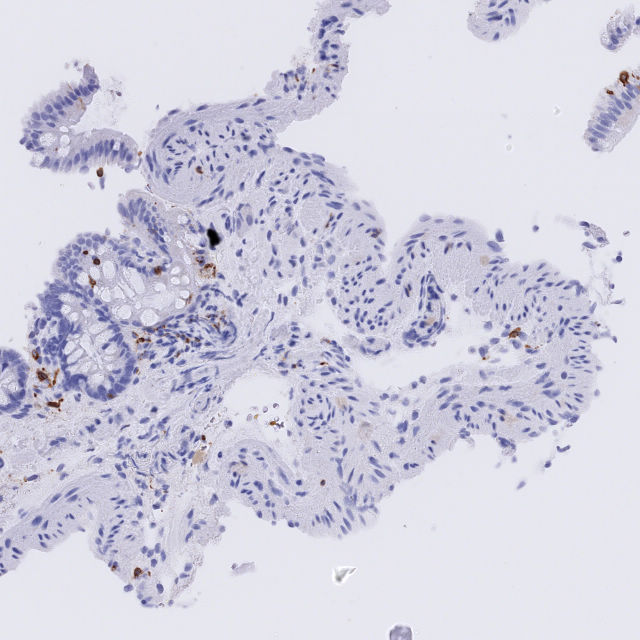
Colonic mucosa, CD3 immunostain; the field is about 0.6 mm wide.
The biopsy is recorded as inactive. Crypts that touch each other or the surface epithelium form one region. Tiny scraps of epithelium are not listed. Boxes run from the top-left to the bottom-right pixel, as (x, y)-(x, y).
Epithelium:
(22, 66)-(143, 173)
(585, 70)-(639, 153)
(604, 14)-(639, 52)
(41, 188)-(217, 403)
(0, 347)-(31, 416)
Epithelium makes up about 20% of the tissue, in 5 regions, 3 cut by the border.